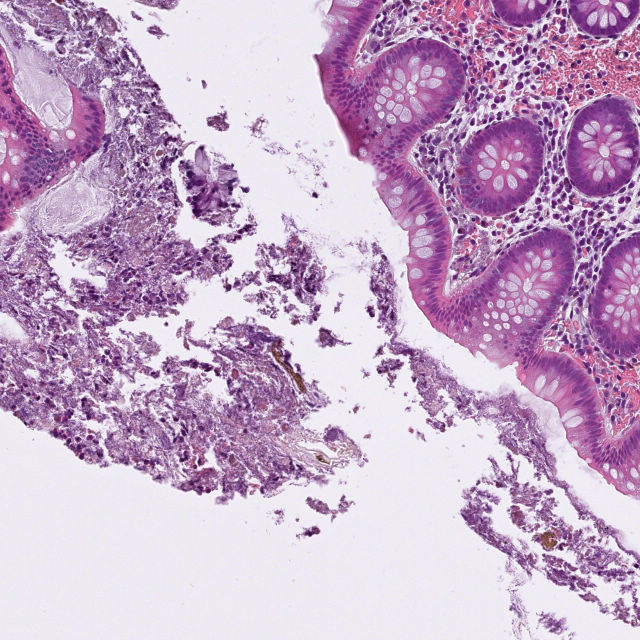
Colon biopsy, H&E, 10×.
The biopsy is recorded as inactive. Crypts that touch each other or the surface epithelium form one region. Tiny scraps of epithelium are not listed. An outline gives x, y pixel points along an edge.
Epithelium:
(0, 43) (0, 134) (5, 146) (0, 162) (2, 231) (14, 223) (22, 208) (98, 151) (106, 117) (100, 95) (70, 79) (69, 124) (64, 128) (44, 124) (18, 96) (14, 74)
(332, 0) (328, 39) (317, 58) (324, 98) (351, 153) (373, 167) (380, 198) (408, 234) (406, 274) (415, 303) (435, 329) (500, 368) (516, 362) (517, 378) (557, 409) (578, 455) (617, 490) (639, 499) (639, 421) (612, 436) (590, 378) (544, 345) (573, 280) (571, 237) (546, 228) (516, 243) (480, 279) (448, 291) (451, 228) (411, 163) (410, 149) (453, 110) (465, 68) (452, 49) (427, 38) (411, 39) (360, 66) (357, 52) (382, 0)
(528, 120) (512, 119) (489, 126) (460, 153) (458, 192) (469, 210) (496, 217) (532, 196) (544, 168) (545, 142)
(498, 18) (511, 25) (525, 26) (539, 20) (555, 0) (492, 0)
(617, 97) (589, 105) (577, 116) (568, 136) (568, 174) (576, 188) (591, 197) (617, 191) (631, 179) (639, 163) (637, 129) (628, 104)
(569, 0) (569, 10) (576, 24) (586, 33) (600, 38) (624, 31) (639, 13) (639, 0)
(198, 152) (182, 168) (193, 214) (199, 219) (212, 222) (224, 214) (235, 184) (228, 176) (229, 171) (225, 165) (218, 169) (214, 178) (207, 165) (206, 155)
(639, 234) (621, 241) (605, 257) (589, 306) (590, 332) (606, 353) (619, 359) (639, 354)
Epithelium makes up about 30% of the tissue, in 8 regions, 6 cut by the border.